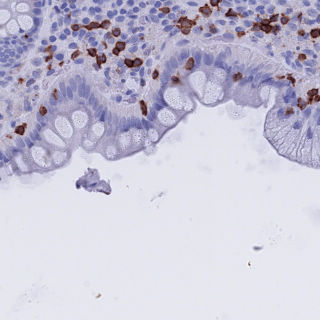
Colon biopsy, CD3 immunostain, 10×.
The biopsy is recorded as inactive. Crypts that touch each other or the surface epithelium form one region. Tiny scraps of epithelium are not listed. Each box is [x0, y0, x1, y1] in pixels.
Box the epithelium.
[0, 44, 319, 183]
[0, 0, 47, 69]
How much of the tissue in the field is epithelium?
About 50%.